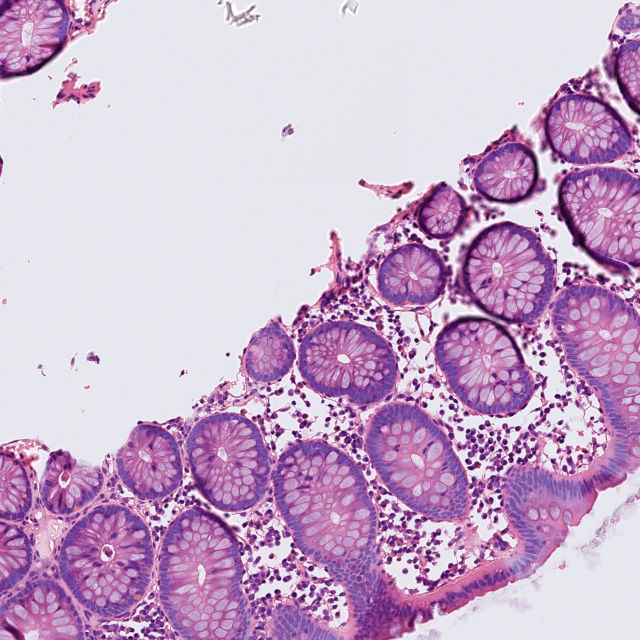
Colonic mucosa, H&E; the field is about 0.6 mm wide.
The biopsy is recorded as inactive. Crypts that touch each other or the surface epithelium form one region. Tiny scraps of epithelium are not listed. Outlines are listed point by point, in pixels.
Epithelium makes up about 60% of the tissue, in 16 regions, 7 cut by the border.
Epithelium:
(0, 0) (0, 76) (9, 80) (40, 71) (67, 45) (71, 12) (66, 0)
(570, 92) (542, 111) (542, 143) (567, 163) (594, 167) (561, 181) (558, 213) (575, 244) (599, 265) (620, 274) (639, 270) (639, 177) (608, 166) (633, 146) (632, 129) (599, 96)
(634, 39) (617, 48) (605, 67) (631, 110) (639, 117) (639, 39)
(405, 244) (392, 250) (379, 266) (378, 292) (398, 307) (428, 305) (445, 293) (449, 271) (434, 249) (421, 243)
(443, 182) (422, 198) (415, 216) (419, 228) (427, 237) (447, 243) (467, 226) (470, 209) (464, 197)
(511, 221) (485, 228) (465, 250) (461, 290) (482, 315) (449, 323) (433, 349) (450, 389) (474, 412) (491, 417) (522, 410) (535, 392) (522, 351) (506, 326) (538, 320) (558, 280) (539, 237)
(529, 146) (510, 142) (482, 159) (473, 172) (473, 185) (482, 198) (493, 204) (512, 206) (531, 199) (538, 192) (539, 162)
(637, 311) (617, 294) (588, 283) (570, 283) (558, 298) (552, 324) (566, 360) (598, 400) (609, 435) (605, 450) (578, 474) (539, 465) (512, 467) (503, 482) (503, 510) (516, 544) (505, 556) (421, 596) (403, 593) (384, 570) (378, 512) (360, 466) (320, 439) (299, 440) (272, 471) (269, 450) (251, 420) (233, 412) (203, 418) (186, 441) (197, 490) (214, 507) (236, 514) (256, 506) (271, 479) (275, 505) (296, 547) (322, 566) (346, 597) (343, 627) (287, 604) (274, 614) (267, 639) (396, 639) (433, 620) (435, 610) (450, 614) (536, 572) (569, 528) (592, 510) (599, 493) (639, 467)
(243, 355) (246, 373) (260, 385) (279, 381) (297, 360) (302, 377) (315, 392) (362, 406) (377, 403) (389, 394) (400, 370) (390, 344) (373, 329) (353, 321) (322, 324) (297, 349) (279, 323) (272, 321) (256, 332)
(1, 448) (0, 597) (24, 578) (31, 569) (35, 556) (33, 540) (18, 524) (32, 508) (33, 484) (23, 461) (12, 452)
(57, 451) (46, 463) (40, 496) (50, 512) (65, 516) (84, 507) (100, 493) (107, 472) (101, 466) (88, 466) (67, 452)
(117, 504) (95, 508) (62, 540) (57, 555) (60, 575) (72, 595) (106, 619) (119, 617) (141, 600) (154, 562) (147, 525)
(140, 423) (117, 452) (115, 467) (133, 494) (145, 501) (157, 501) (171, 495) (183, 481) (181, 451) (167, 430)
(182, 513) (161, 543) (158, 598) (182, 639) (249, 639) (243, 552) (234, 530) (200, 507)
(379, 410) (367, 430) (365, 450) (381, 481) (397, 499) (433, 521) (464, 521) (471, 510) (470, 483) (448, 435) (415, 405) (392, 403)
(0, 606) (0, 639) (86, 639) (81, 615) (52, 579) (28, 582)